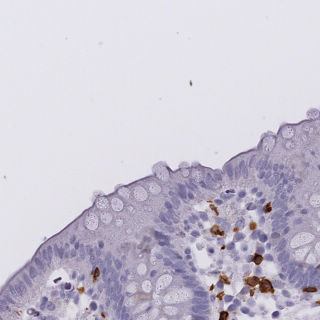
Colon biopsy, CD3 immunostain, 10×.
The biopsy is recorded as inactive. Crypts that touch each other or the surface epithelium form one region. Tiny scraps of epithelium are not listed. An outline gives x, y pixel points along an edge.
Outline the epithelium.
(319, 115) (284, 122) (220, 167) (160, 165) (101, 192) (0, 288) (0, 319) (23, 319) (58, 270) (98, 286) (113, 319) (213, 319) (210, 291) (184, 251) (183, 220) (237, 187) (255, 186) (269, 199) (269, 242) (282, 279) (301, 294) (318, 294)
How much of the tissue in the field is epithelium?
About 65%.